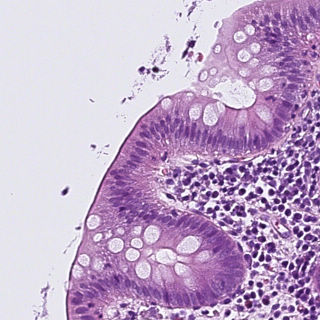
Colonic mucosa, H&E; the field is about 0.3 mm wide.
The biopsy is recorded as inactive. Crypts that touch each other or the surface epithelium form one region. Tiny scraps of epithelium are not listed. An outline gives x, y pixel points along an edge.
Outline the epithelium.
319,0 257,1 222,28 212,68 250,87 251,105 220,109 213,97 186,90 138,121 84,221 67,319 105,319 120,300 201,308 244,280 238,244 212,222 168,205 157,193 157,171 169,157 245,157 282,138 310,80 306,50 319,43
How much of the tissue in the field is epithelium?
About 55%.